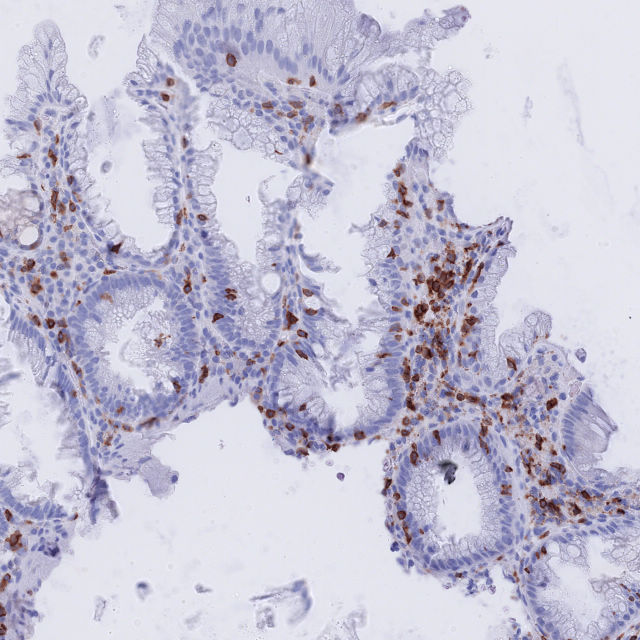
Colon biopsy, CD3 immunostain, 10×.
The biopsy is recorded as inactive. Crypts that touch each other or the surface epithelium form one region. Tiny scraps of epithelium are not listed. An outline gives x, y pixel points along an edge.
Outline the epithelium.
37,26 6,99 4,137 17,151 0,159 0,173 27,184 0,193 0,245 29,252 43,242 37,161 44,119 62,111 65,183 107,255 165,267 181,242 185,203 212,324 240,349 275,351 274,412 336,446 391,427 405,406 413,302 408,173 443,163 469,110 461,72 442,75 427,60 468,9 427,12 398,33 353,0 156,0 137,69 123,80 144,108 138,120 158,134 141,147 149,178 161,182 152,206 172,229 150,251 99,218 101,194 90,194 88,155 119,135 119,92 86,113 51,20; excluding 356,373 364,388 368,404 350,425 342,425 336,418 336,412 325,400 322,390 324,387 336,390 338,384 350,385 353,374; excluding 203,95 210,98 205,113 208,126 218,134 220,140 228,142 239,151 258,150 266,158 301,173 289,185 284,199 271,201 262,187 257,190 265,218 262,223 263,236 255,249 255,264 247,260 241,261 236,244 219,232 221,224 216,218 217,199 210,186 218,170 221,146 213,141 206,148 198,149 194,146 193,131 200,121 197,112; excluding 261,69 288,83 308,85 329,95 333,132 368,123 376,127 407,118 413,121 413,137 386,176 386,203 359,230 367,245 367,289 376,298 361,308 355,326 333,311 339,304 324,294 325,284 300,270 300,260 315,273 341,269 320,253 305,251 297,217 299,208 311,217 318,208 324,208 335,185 299,156 275,100 256,81
506,234 478,267 461,303 463,319 456,356 457,368 469,374 479,387 502,393 518,377 537,347 549,342 553,328 552,317 537,311 496,337 500,322 494,304 497,287 509,268 508,259 517,254
2,308 0,323 3,328 8,329 5,340 16,348 18,361 30,366 36,385 48,390 49,404 59,411 57,424 66,426 61,436 60,453 76,461 80,459 82,467 71,474 78,479 80,485 63,498 66,502 74,504 69,512 55,499 60,488 57,482 48,485 45,495 33,499 19,491 25,470 29,471 28,479 32,481 36,478 37,471 31,462 20,466 0,463 0,542 10,529 13,515 36,521 66,522 73,527 81,522 84,530 96,526 106,515 114,521 117,520 120,512 94,456 77,388 58,355 50,348 47,338 35,324 12,305 4,319 5,309
124,272 103,278 77,305 66,351 78,382 105,413 149,429 185,401 201,340 179,286; excluding 159,299 162,308 152,312 149,319 136,329 144,348 139,366 148,377 152,378 151,391 147,392 143,388 136,388 131,380 110,368 109,352 105,349 105,345 111,339 112,328 116,323 121,322 126,316 146,310 156,299
484,423 461,420 436,428 399,463 395,515 414,559 432,577 489,564 515,546 514,470; excluding 459,458 468,466 477,481 476,488 482,497 482,531 456,540 453,535 446,538 441,536 446,527 437,514 439,494 434,480 441,476 446,483 452,483 457,471 455,460
639,509 555,533 527,560 523,601 548,639 615,639 639,619; excluding 597,537 603,543 611,544 604,555 612,564 625,569 618,576 604,574 591,581 591,587 603,598 604,605 598,619 584,627 574,619 560,600 551,597 551,593 560,588 562,581 550,564 550,560 556,557 563,564 586,567 589,561 590,539
586,385 561,416 560,453 577,478 599,493 627,491 639,497 639,469 621,466 608,470 601,465 602,456 618,430 595,389
304,578 295,580 288,586 281,587 275,597 268,599 269,602 274,604 285,602 288,605 292,604 294,606 294,609 287,618 290,624 294,624 304,618 312,605 312,599
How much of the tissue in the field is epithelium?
About 65%.